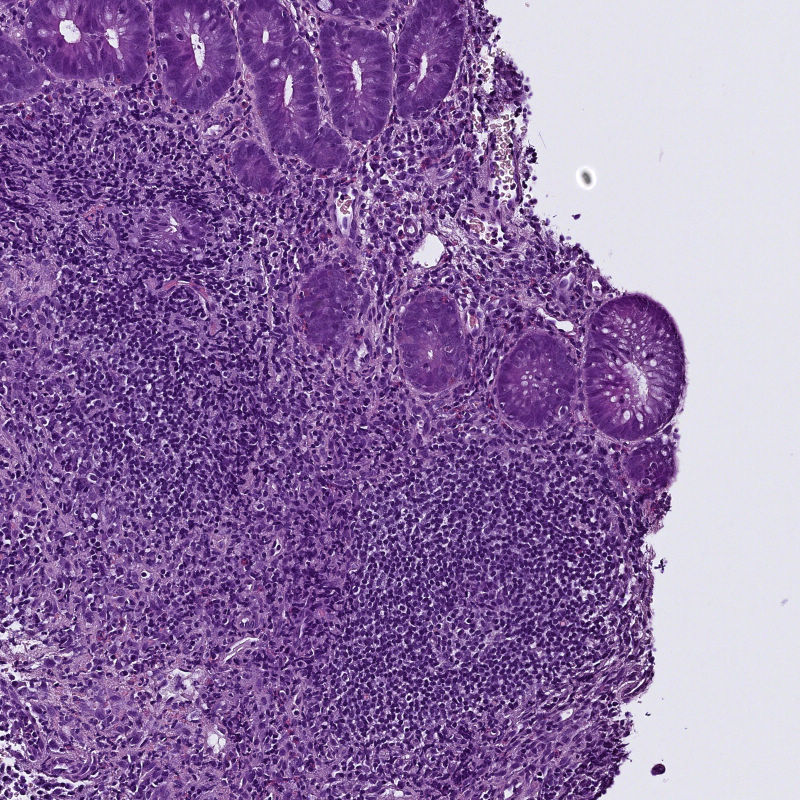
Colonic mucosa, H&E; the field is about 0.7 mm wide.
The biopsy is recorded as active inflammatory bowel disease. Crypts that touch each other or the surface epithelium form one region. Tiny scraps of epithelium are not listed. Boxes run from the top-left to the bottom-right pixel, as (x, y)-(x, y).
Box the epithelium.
(0, 25)-(43, 105)
(24, 0)-(150, 84)
(154, 0)-(348, 169)
(308, 0)-(466, 141)
(139, 199)-(202, 261)
(231, 141)-(278, 192)
(296, 261)-(359, 357)
(397, 291)-(470, 393)
(496, 332)-(577, 428)
(584, 294)-(687, 441)
(626, 443)-(676, 493)
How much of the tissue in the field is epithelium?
About 15%.